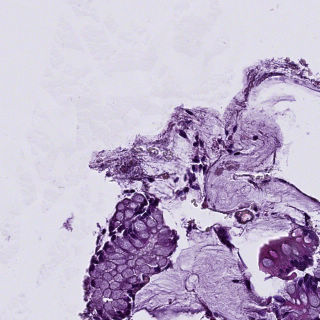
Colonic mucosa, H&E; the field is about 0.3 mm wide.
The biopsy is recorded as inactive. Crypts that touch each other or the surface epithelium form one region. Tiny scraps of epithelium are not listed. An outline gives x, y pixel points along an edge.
Epithelium:
154,198 136,194 115,206 110,239 96,241 83,282 83,319 132,319 137,294 153,276 174,268 178,241
308,215 293,221 289,233 259,255 265,273 289,282 285,294 271,297 265,307 276,319 319,319 319,239
Epithelium makes up about 25% of the tissue, in 2 regions, 2 cut by the border.